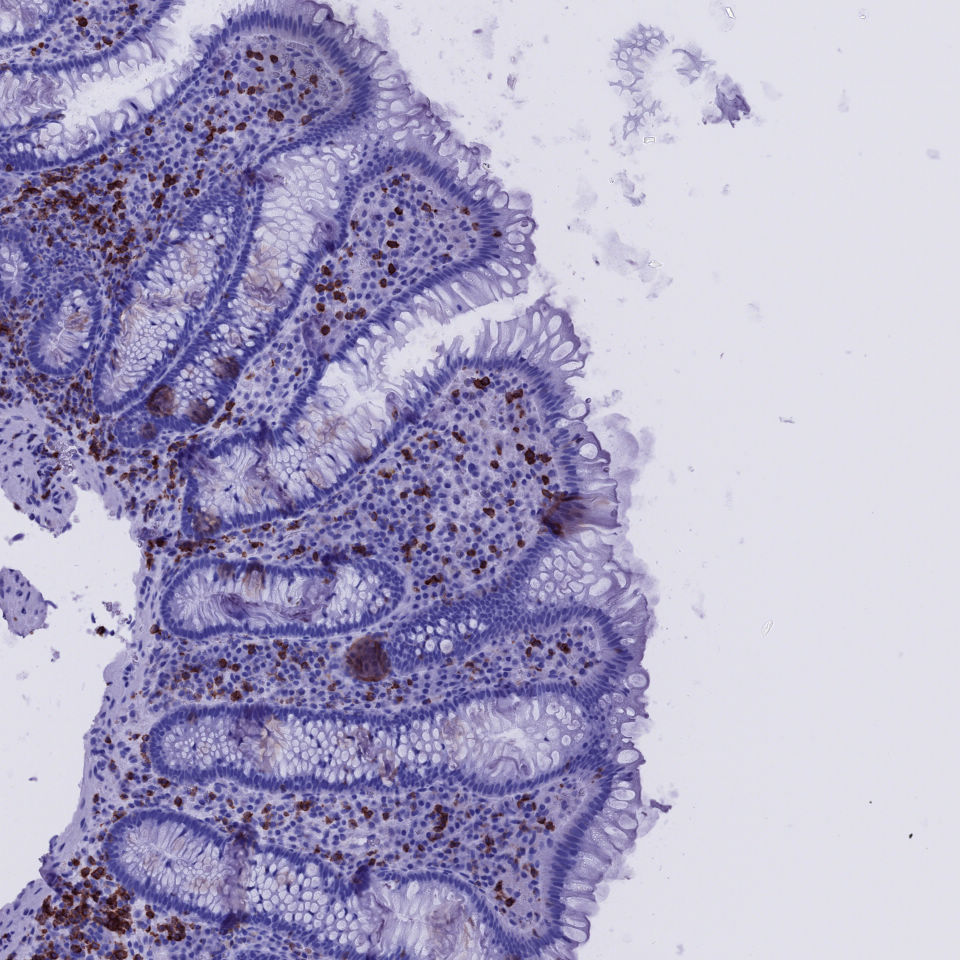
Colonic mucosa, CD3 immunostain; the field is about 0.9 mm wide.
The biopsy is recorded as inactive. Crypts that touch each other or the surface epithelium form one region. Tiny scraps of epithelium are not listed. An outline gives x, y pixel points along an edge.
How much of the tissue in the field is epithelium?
About 55%.
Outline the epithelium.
(0, 65) (0, 134) (15, 134) (0, 142) (0, 171) (25, 173) (100, 155) (177, 107) (236, 41) (272, 35) (315, 49) (343, 81) (344, 101) (253, 168) (252, 221) (219, 307) (114, 431) (121, 444) (138, 447) (207, 423) (295, 312) (318, 265) (341, 248) (362, 191) (409, 172) (468, 216) (474, 253) (320, 351) (277, 427) (186, 448) (181, 526) (204, 540) (296, 516) (374, 462) (459, 374) (510, 372) (527, 382) (560, 478) (556, 503) (500, 577) (415, 613) (388, 636) (359, 639) (343, 667) (356, 679) (378, 680) (589, 624) (599, 639) (597, 665) (584, 679) (508, 682) (392, 715) (266, 702) (186, 705) (155, 724) (145, 748) (158, 773) (178, 784) (224, 779) (271, 794) (390, 794) (446, 781) (504, 797) (572, 776) (587, 798) (549, 842) (542, 917) (529, 931) (509, 926) (451, 874) (364, 865) (345, 876) (312, 854) (248, 834) (224, 836) (173, 811) (135, 811) (116, 822) (102, 846) (109, 870) (147, 902) (221, 926) (264, 927) (334, 959) (576, 959) (603, 887) (638, 835) (651, 630) (639, 586) (648, 575) (621, 529) (611, 456) (573, 383) (585, 377) (588, 355) (570, 314) (541, 299) (512, 319) (485, 320) (471, 346) (460, 335) (437, 345) (399, 383) (388, 364) (427, 320) (445, 326) (522, 291) (536, 261) (530, 199) (508, 191) (484, 150) (468, 145) (416, 92) (384, 39) (324, 2) (252, 0) (223, 12) (220, 23) (190, 37) (185, 60) (174, 59) (144, 87) (148, 104) (127, 96) (84, 124) (67, 123) (81, 92) (168, 61) (186, 0) (159, 0) (139, 26) (95, 54)
(0, 50) (40, 39) (73, 0) (0, 0)
(664, 36) (651, 34) (648, 29) (642, 27) (634, 30) (618, 46) (620, 60) (631, 72) (638, 73) (638, 66) (652, 59) (663, 47)
(0, 230) (0, 295) (8, 304) (20, 306) (29, 298) (39, 277) (38, 258) (22, 228)
(236, 185) (204, 194) (123, 280) (92, 379) (92, 400) (103, 412) (142, 396) (215, 302) (245, 224)
(80, 277) (63, 281) (49, 292) (25, 339) (29, 361) (49, 375) (71, 376) (82, 368) (102, 327) (101, 295)
(406, 584) (384, 561) (343, 551) (315, 567) (205, 557) (168, 585) (160, 614) (171, 632) (191, 640) (226, 633) (324, 638) (376, 624) (402, 601)